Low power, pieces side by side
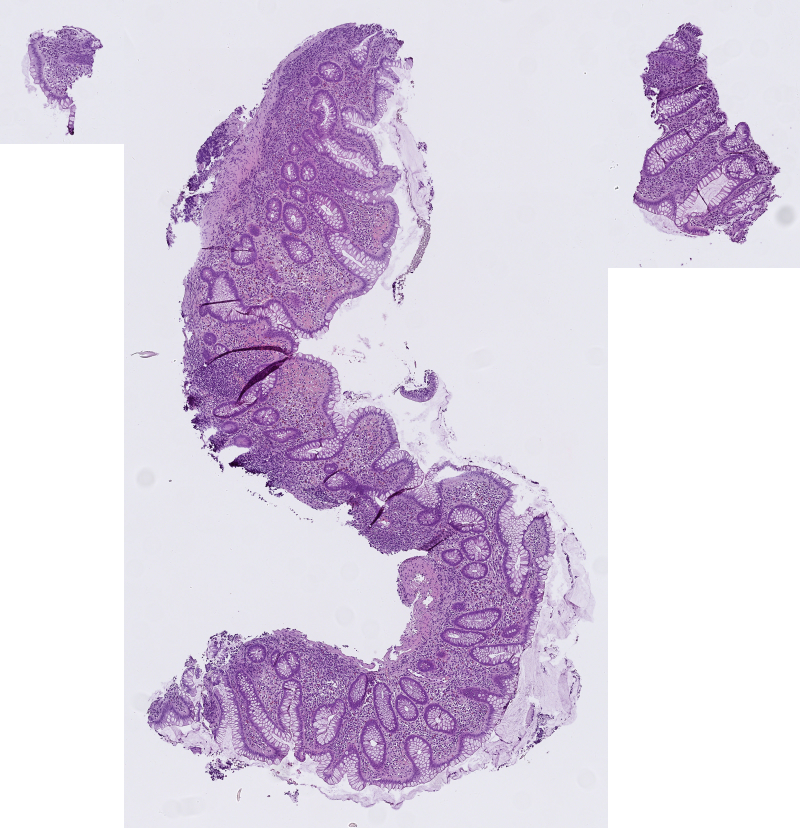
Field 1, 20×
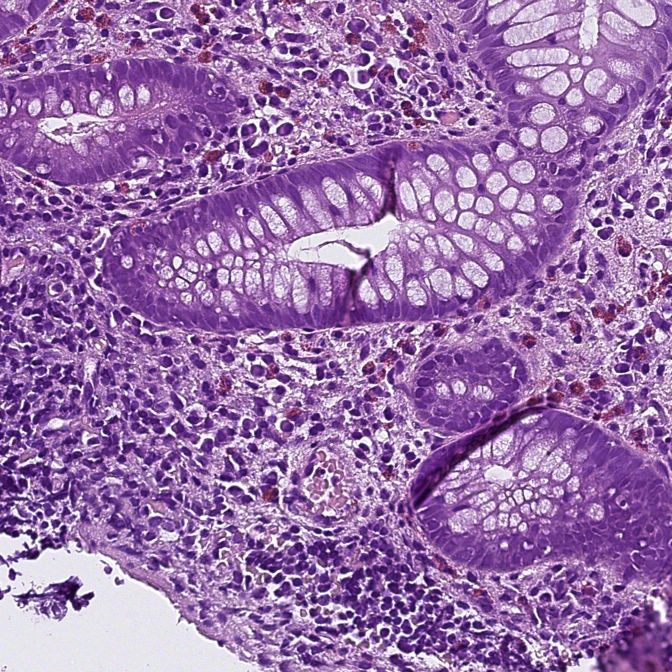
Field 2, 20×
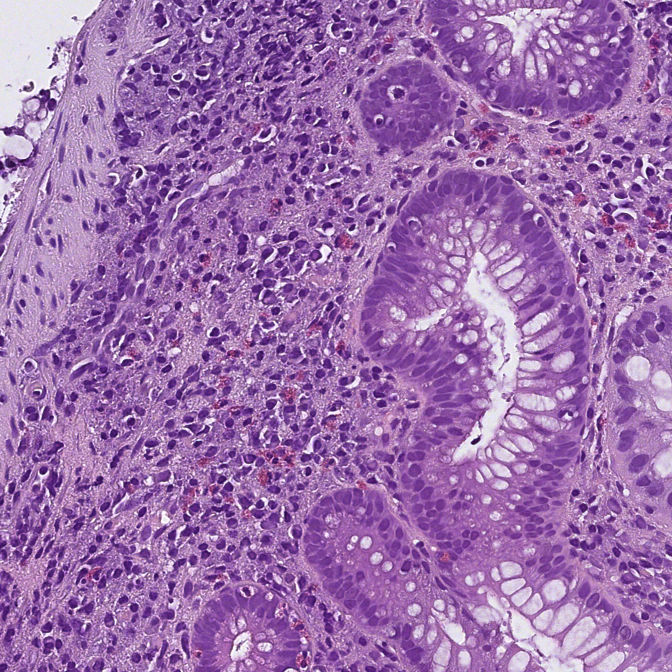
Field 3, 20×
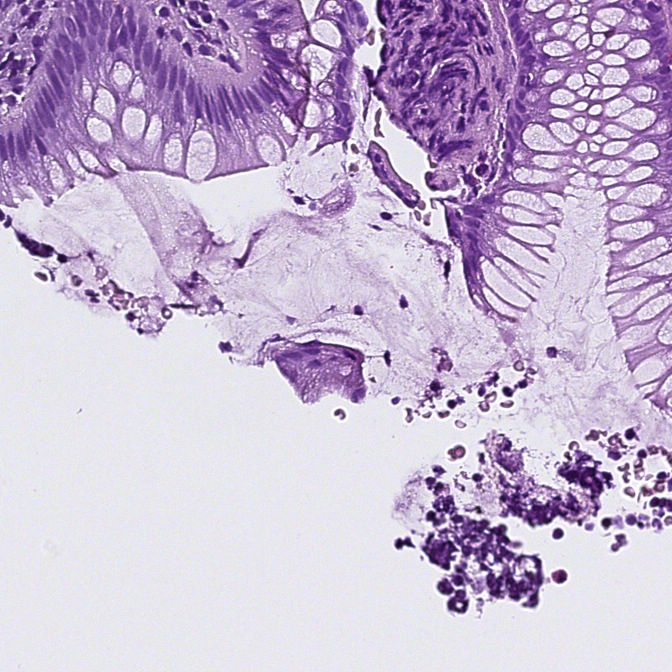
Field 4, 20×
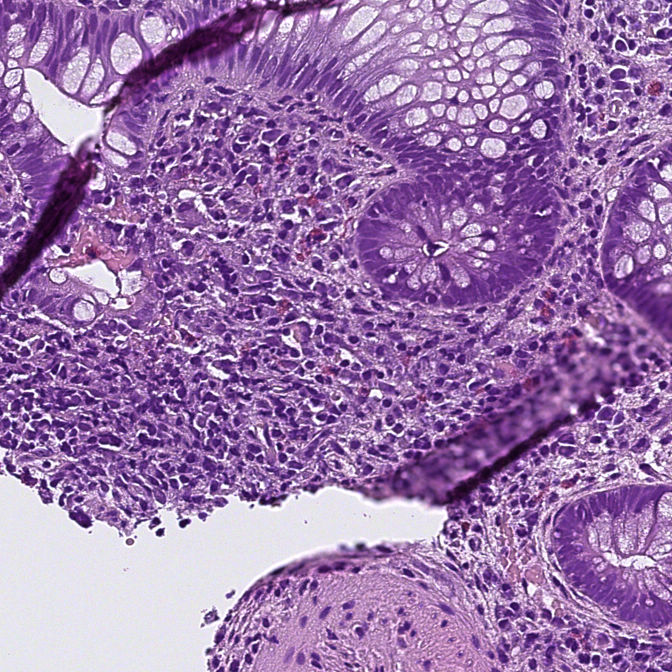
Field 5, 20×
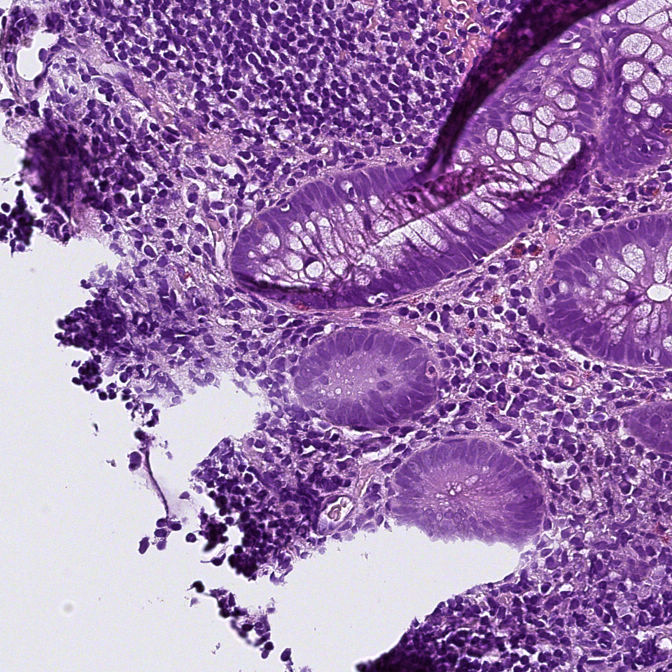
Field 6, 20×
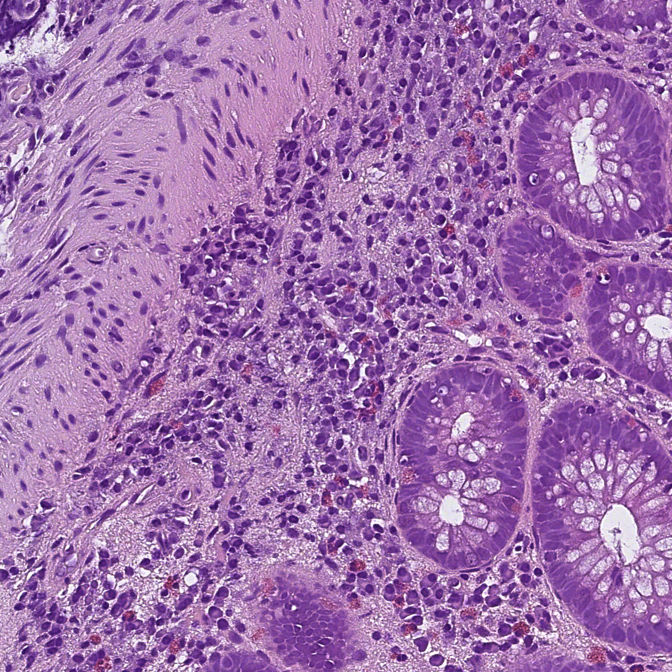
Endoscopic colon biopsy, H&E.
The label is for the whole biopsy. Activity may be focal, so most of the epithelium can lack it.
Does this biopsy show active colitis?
Inactive: the epithelium is free of neutrophils.